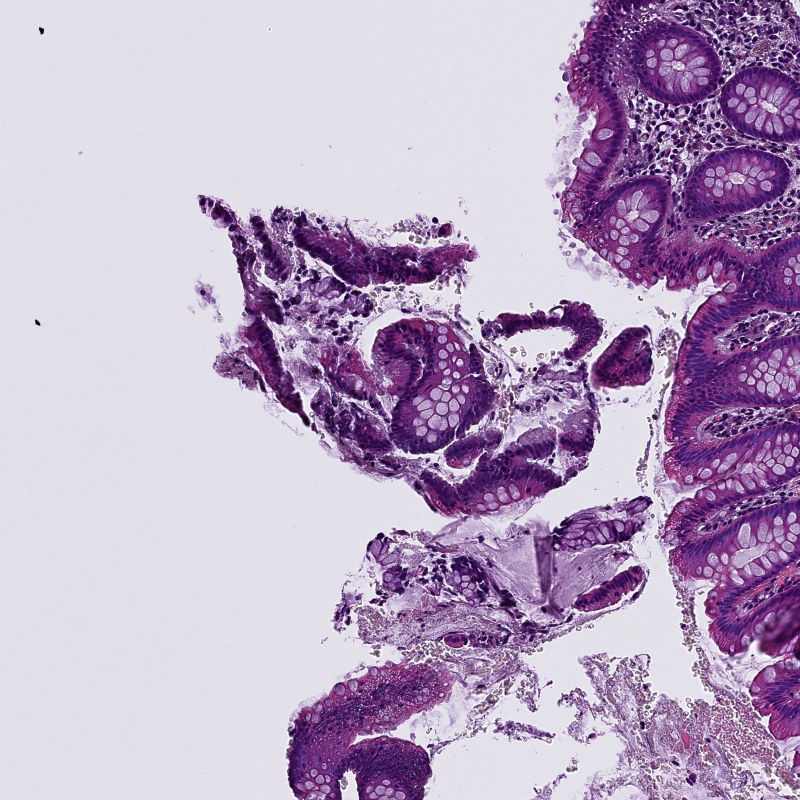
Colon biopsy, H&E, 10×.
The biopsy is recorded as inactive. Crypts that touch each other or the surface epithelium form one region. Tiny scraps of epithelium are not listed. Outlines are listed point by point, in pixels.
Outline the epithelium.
(600, 0) (564, 74) (576, 106) (595, 123) (562, 208) (575, 235) (634, 283) (650, 287) (663, 280) (676, 292) (710, 281) (715, 289) (689, 322) (666, 407) (663, 465) (682, 492) (694, 494) (673, 508) (664, 542) (681, 574) (712, 585) (704, 606) (720, 651) (735, 661) (755, 641) (773, 660) (750, 686) (753, 704) (775, 737) (799, 739) (799, 585) (743, 611) (746, 599) (799, 561) (799, 498) (759, 508) (715, 534) (698, 534) (711, 516) (799, 476) (799, 423) (771, 424) (725, 441) (699, 437) (701, 424) (719, 411) (799, 404) (799, 333) (734, 354) (721, 348) (730, 327) (759, 308) (799, 312) (799, 235) (752, 253) (724, 242) (668, 239) (664, 222) (672, 200) (664, 180) (642, 176) (604, 190) (629, 125) (620, 87) (632, 84) (654, 99) (689, 105) (717, 89) (722, 65) (693, 30) (663, 21) (640, 23) (643, 9) (673, 0)
(725, 86) (719, 100) (721, 110) (740, 132) (765, 141) (799, 141) (796, 79) (777, 69) (749, 66)
(201, 194) (198, 197) (198, 205) (202, 213) (211, 217) (215, 227) (227, 230) (244, 290) (245, 323) (238, 328) (241, 351) (257, 367) (280, 403) (295, 413) (301, 412) (303, 407) (301, 395) (296, 390) (295, 380) (283, 367) (272, 331) (268, 326) (269, 319) (279, 323) (284, 319) (282, 309) (277, 304) (275, 292) (265, 285) (259, 285) (253, 272) (255, 261) (260, 259) (264, 265) (265, 275) (281, 284) (290, 277) (292, 271) (290, 261) (270, 238) (261, 218) (254, 217) (251, 220) (254, 236) (260, 244) (259, 251) (255, 253) (251, 249) (248, 235) (242, 228) (236, 213) (221, 199) (217, 200)
(294, 222) (296, 244) (334, 272) (323, 277) (319, 270) (312, 269) (304, 288) (318, 300) (341, 298) (327, 308) (329, 314) (341, 317) (349, 312) (353, 317) (368, 318) (375, 310) (375, 302) (362, 292) (365, 287) (427, 283) (451, 273) (464, 261) (473, 261) (476, 255) (468, 244) (425, 249) (409, 245) (376, 246) (353, 237) (334, 238) (304, 216)
(794, 178) (777, 155) (749, 146) (727, 148) (692, 171) (684, 188) (684, 212) (695, 222) (743, 213) (780, 197)
(320, 356) (324, 373) (340, 392) (381, 417) (386, 414) (380, 398) (393, 404) (387, 430) (357, 404) (345, 405) (337, 430) (361, 448) (417, 455) (445, 448) (450, 466) (475, 466) (462, 482) (422, 475) (423, 491) (447, 515) (492, 517) (545, 496) (563, 481) (543, 462) (554, 453) (585, 453) (596, 437) (598, 410) (589, 391) (562, 422) (531, 429) (500, 453) (502, 435) (495, 430) (453, 444) (491, 410) (496, 395) (476, 346) (447, 322) (412, 318) (382, 329) (370, 365) (349, 349) (333, 348)
(603, 328) (588, 304) (563, 299) (546, 312) (539, 311) (529, 315) (501, 313) (496, 319) (485, 321) (481, 327) (481, 335) (493, 343) (498, 338) (508, 339) (522, 331) (560, 329) (570, 333) (573, 338) (571, 345) (564, 352) (564, 356) (573, 361) (596, 345)
(646, 327) (632, 327) (613, 341) (592, 369) (594, 386) (611, 389) (634, 387) (651, 379) (654, 362)
(650, 500) (640, 496) (622, 509) (621, 517) (602, 519) (586, 512) (573, 514) (565, 519) (550, 539) (550, 544) (558, 556) (632, 540) (643, 530)
(373, 543) (370, 549) (382, 572) (383, 584) (391, 592) (402, 593) (408, 582) (408, 573) (400, 552) (385, 540)
(454, 560) (446, 581) (468, 606) (473, 607) (501, 595) (495, 581) (479, 561) (471, 556)
(646, 574) (640, 566) (632, 566) (598, 587) (580, 594) (570, 606) (584, 613) (597, 612) (613, 606) (637, 588) (645, 579)
(455, 678) (422, 665) (388, 662) (339, 683) (304, 708) (294, 722) (288, 781) (295, 796) (343, 799) (341, 780) (351, 772) (359, 799) (423, 799) (432, 774) (423, 749) (400, 738) (382, 736) (357, 744) (353, 738) (395, 730) (413, 714) (442, 702)
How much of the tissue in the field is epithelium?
About 50%.